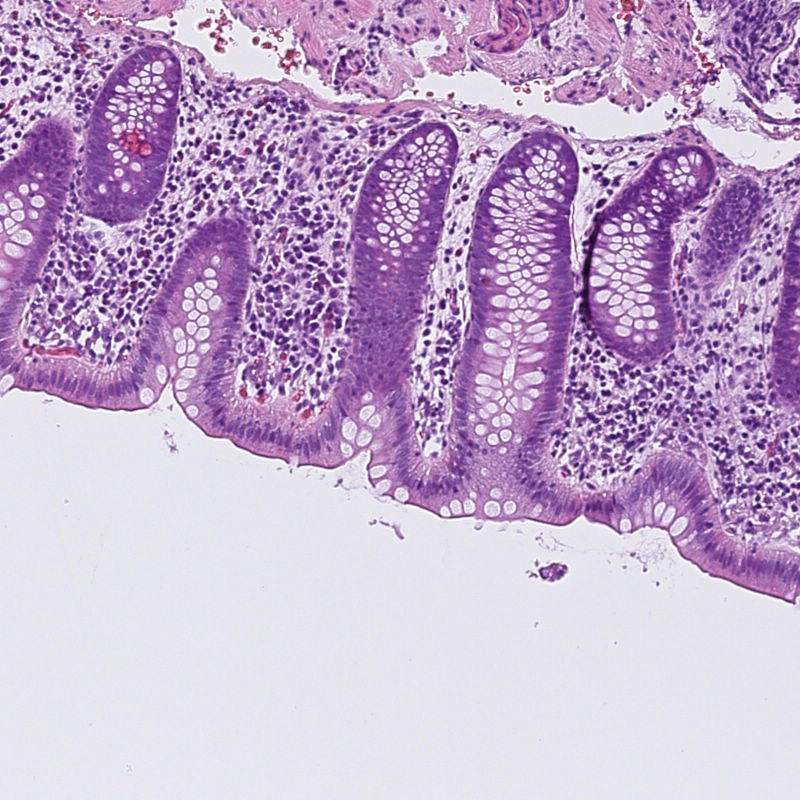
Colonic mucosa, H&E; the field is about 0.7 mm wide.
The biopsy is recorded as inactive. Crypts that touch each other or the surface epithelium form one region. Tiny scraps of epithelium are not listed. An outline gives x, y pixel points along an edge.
Epithelium makes up about 40% of the tissue, in 5 regions, 2 cut by the border.
Epithelium:
(0, 170) (0, 382) (10, 375) (12, 388) (127, 411) (156, 403) (170, 384) (185, 416) (204, 433) (254, 455) (333, 469) (368, 452) (372, 486) (389, 483) (382, 497) (437, 515) (446, 509) (450, 518) (566, 526) (582, 515) (618, 533) (657, 528) (713, 576) (791, 602) (799, 598) (799, 554) (748, 545) (724, 530) (707, 458) (695, 443) (687, 444) (685, 458) (662, 454) (600, 492) (559, 478) (550, 444) (574, 319) (571, 208) (580, 167) (556, 132) (539, 130) (520, 141) (476, 206) (470, 331) (454, 385) (451, 436) (433, 461) (422, 453) (414, 428) (410, 372) (459, 159) (449, 126) (428, 121) (412, 129) (365, 178) (352, 222) (359, 332) (346, 375) (308, 424) (235, 391) (252, 272) (251, 232) (241, 219) (213, 219) (187, 241) (134, 349) (114, 369) (103, 371) (66, 353) (28, 358) (19, 330) (70, 186) (76, 142) (68, 125) (58, 118) (40, 122)
(161, 44) (147, 45) (120, 64) (91, 116) (83, 198) (90, 216) (110, 226) (137, 220) (164, 183) (183, 71) (175, 53)
(693, 144) (661, 153) (593, 220) (585, 252) (585, 316) (609, 348) (641, 365) (661, 358) (677, 329) (673, 226) (708, 195) (717, 174) (709, 153)
(748, 177) (732, 182) (723, 190) (704, 223) (696, 252) (697, 287) (708, 301) (729, 274) (741, 249) (750, 241) (763, 208) (763, 193)
(799, 208) (786, 243) (770, 365) (772, 385) (791, 406) (799, 405)